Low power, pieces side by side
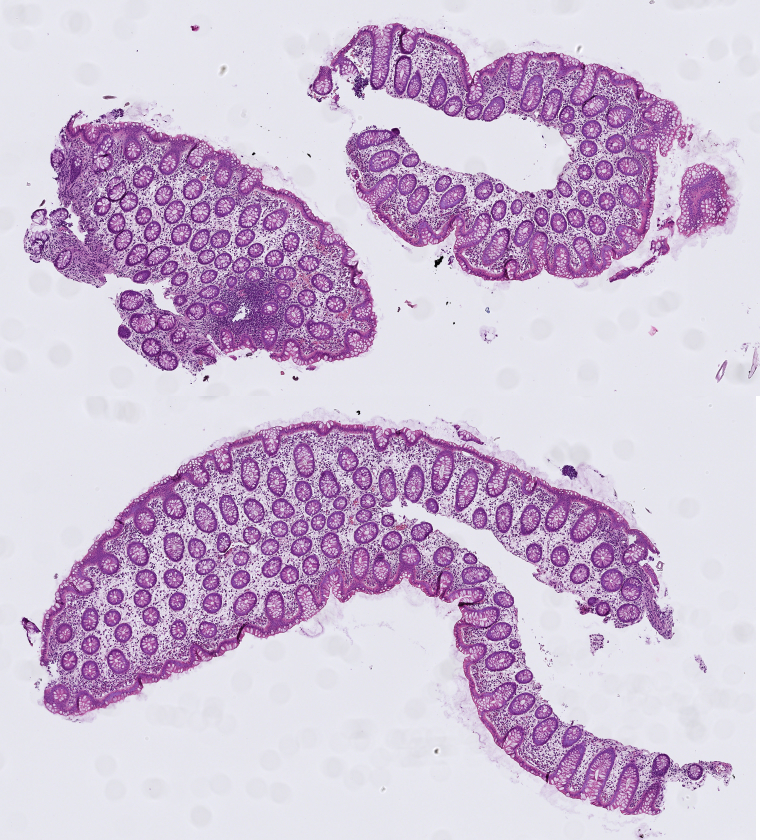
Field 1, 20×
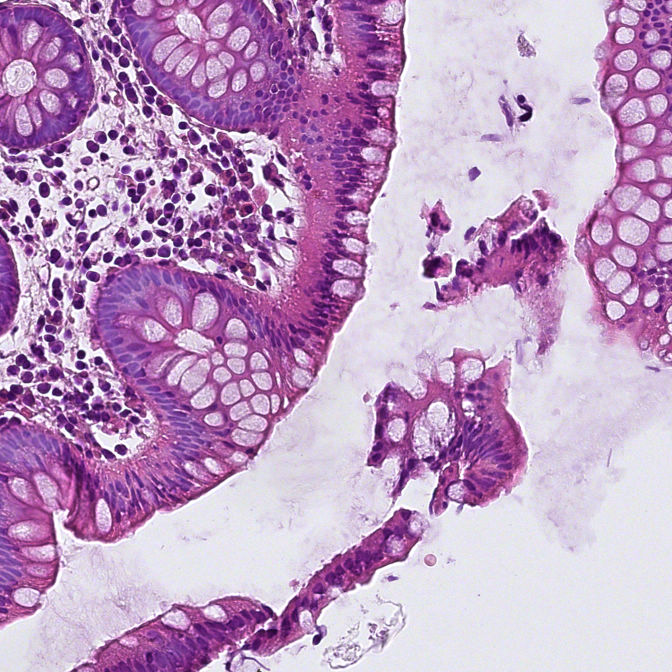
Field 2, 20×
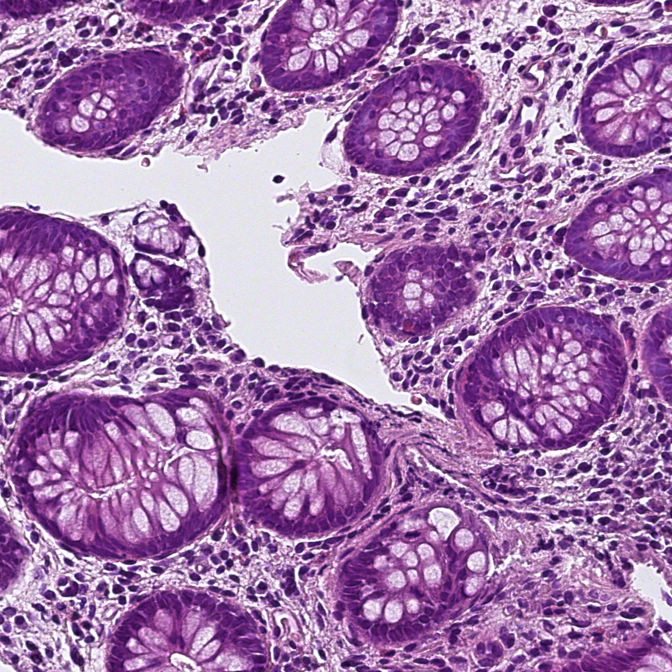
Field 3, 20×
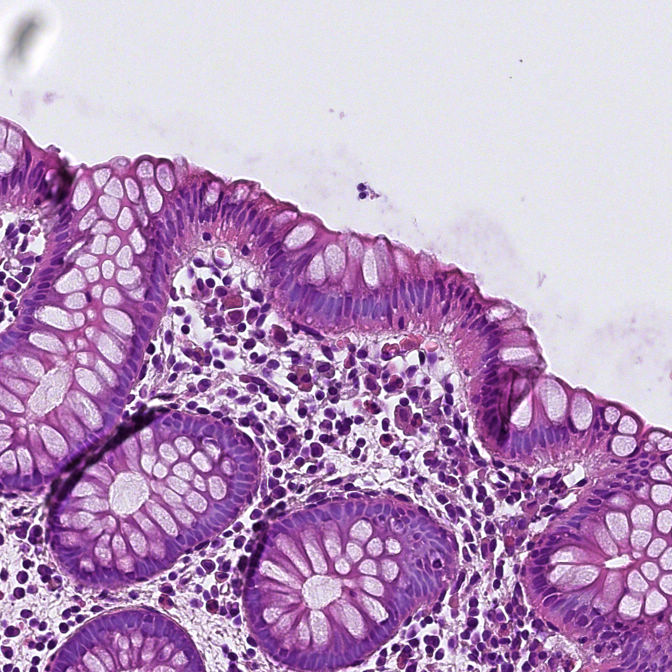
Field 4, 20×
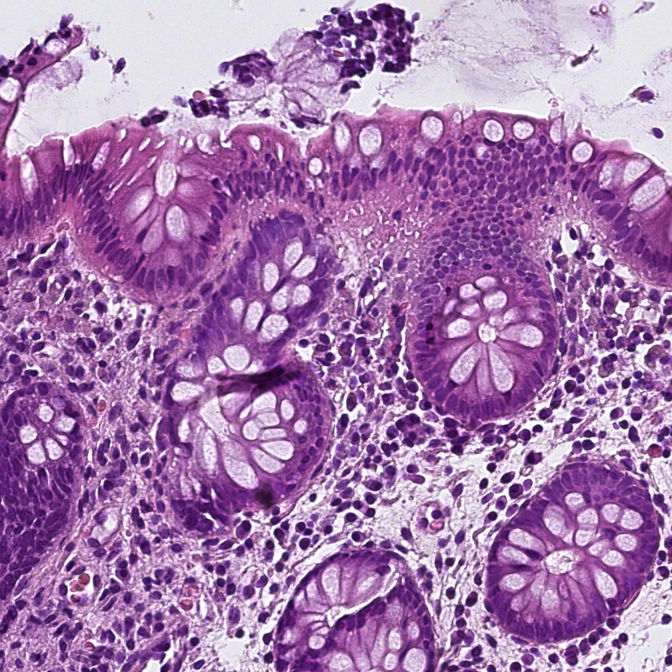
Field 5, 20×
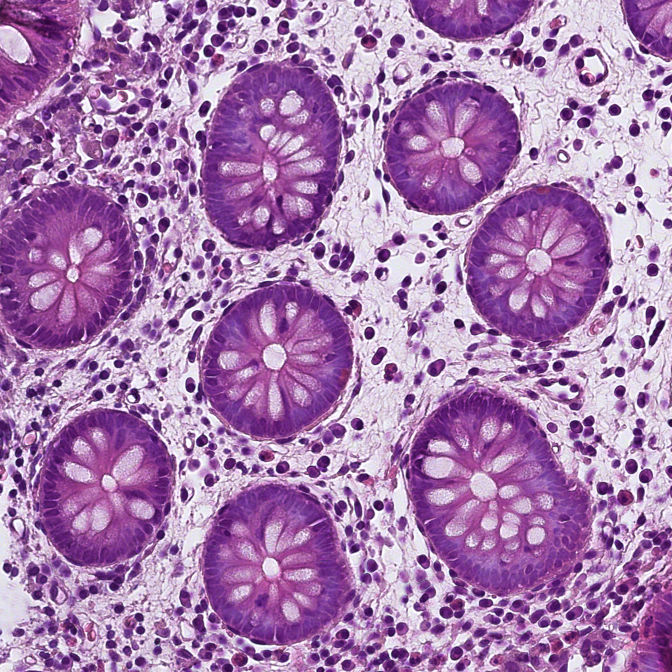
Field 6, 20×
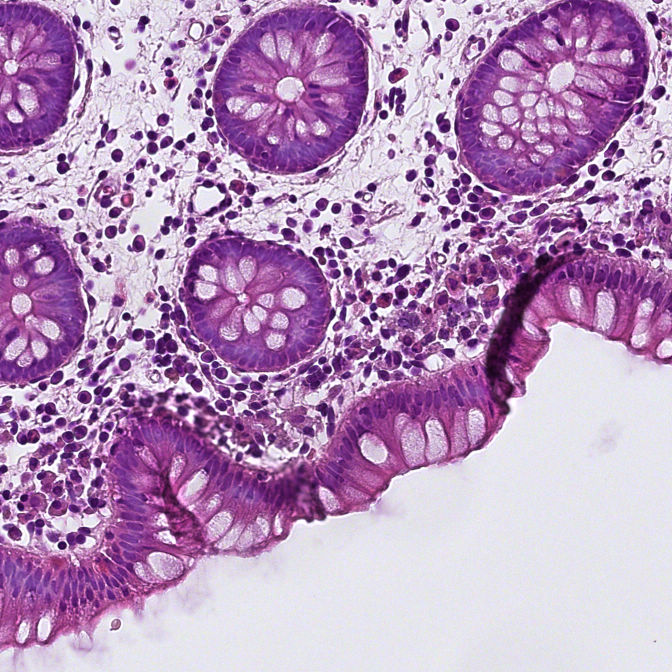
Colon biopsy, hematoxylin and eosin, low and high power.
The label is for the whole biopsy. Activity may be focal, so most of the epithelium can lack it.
Inactive: the epithelium is free of neutrophils.